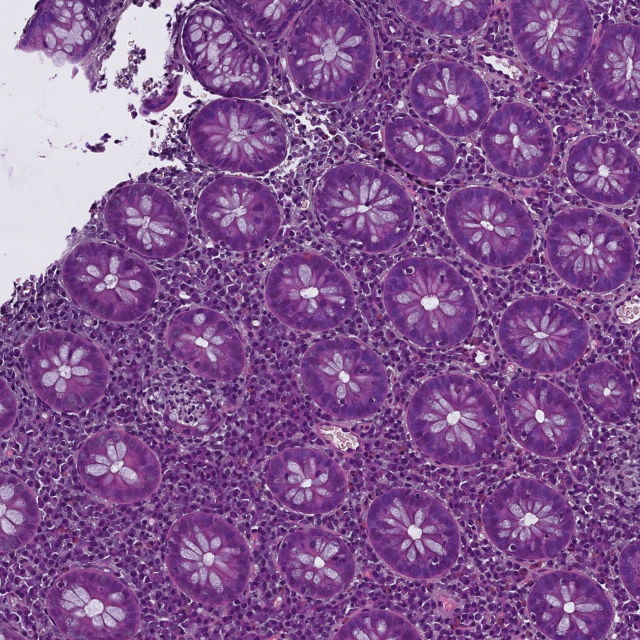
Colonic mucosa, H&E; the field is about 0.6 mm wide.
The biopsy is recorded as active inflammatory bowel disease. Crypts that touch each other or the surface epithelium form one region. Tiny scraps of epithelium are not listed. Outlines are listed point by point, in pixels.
Epithelium:
19,49 62,56 70,62 81,61 95,45 114,0 40,0 23,31
342,1 317,0 307,9 308,0 219,0 217,10 190,12 179,24 181,31 164,67 168,82 164,92 142,99 139,111 148,115 166,107 181,77 171,72 185,70 219,96 190,128 199,157 234,172 260,173 277,166 287,154 287,134 269,110 252,101 266,88 270,69 242,24 271,42 295,21 287,48 291,76 309,97 337,102 364,84 374,59 368,27
386,128 388,152 418,177 434,181 453,168 456,156 452,145 430,127 415,119 400,118
394,1 407,18 430,32 460,37 471,34 487,19 494,0
414,76 409,89 412,105 440,130 465,138 486,124 482,145 498,170 524,179 547,167 554,148 553,137 535,110 512,103 489,117 490,100 485,83 473,70 454,61 432,62
513,0 511,32 524,59 558,82 579,73 594,34 594,22 584,1
620,23 611,26 597,46 591,82 611,106 633,112 639,110 639,28
66,258 62,269 65,287 74,300 95,315 127,322 148,310 156,283 141,261 97,242 85,242
119,187 109,199 105,210 105,219 111,231 130,247 153,260 165,259 178,253 187,239 188,225 174,202 151,185
218,178 200,198 198,217 207,234 239,251 251,251 272,240 281,211 269,189 243,177
291,255 279,262 267,279 266,298 270,308 285,323 301,331 321,332 337,326 351,313 355,302 349,282 319,255
324,177 314,196 314,207 334,236 358,242 376,253 391,249 409,236 414,220 405,189 389,175 366,165 346,164
453,196 446,209 447,224 456,242 472,257 502,268 528,254 535,231 529,214 518,203 489,187 471,187
562,213 547,233 547,256 557,273 568,283 593,293 609,292 623,283 635,257 626,229 614,218 594,210 574,209
582,140 566,163 572,186 584,197 607,205 622,204 632,197 639,185 635,156 614,140 602,137
0,377 0,434 1,434 13,422 17,411 17,403 13,393
37,334 25,348 35,391 61,411 76,412 93,404 102,395 109,375 98,348 71,333
172,322 167,341 178,359 215,380 226,381 240,374 246,361 242,339 224,317 206,308 194,308
320,342 308,352 301,365 302,381 313,399 341,420 372,415 384,402 388,390 388,378 379,358 351,339
400,262 383,289 397,329 426,347 448,347 473,331 478,310 469,285 440,260 415,257
449,373 418,390 407,423 416,445 431,458 466,467 493,449 501,425 488,390 466,375
513,304 503,315 498,337 506,354 519,365 553,374 584,354 589,331 574,312 549,297 527,297
513,382 501,396 515,439 525,448 550,458 571,452 584,430 580,413 572,401 545,380
600,362 582,373 579,378 579,390 583,400 603,421 613,424 630,414 635,395 632,385 620,369 609,362
0,472 0,553 18,549 34,535 40,514 29,489 17,478
82,447 78,455 79,474 100,496 111,501 131,502 147,497 157,487 159,464 151,452 121,430 101,433
273,460 266,482 276,499 290,509 318,515 336,508 344,500 347,490 344,474 321,451 298,448
381,496 367,516 369,537 378,553 408,577 443,575 460,547 458,528 445,508 429,495 409,489 392,489
511,481 484,508 482,523 487,535 497,547 520,560 554,556 573,534 575,520 570,508 557,492 539,482
52,588 48,610 56,626 70,639 129,639 139,626 135,597 123,583 106,573 75,570
189,515 171,531 168,570 175,582 194,598 222,605 246,587 251,573 250,552 242,536 222,519 204,513
293,532 278,555 280,569 291,587 321,599 344,591 356,570 354,557 344,541 319,528
335,638 422,639 416,630 403,618 393,613 377,610 367,610 358,614 339,631
535,584 528,599 528,610 546,635 552,639 600,639 607,633 614,617 613,607 606,593 590,579 559,570 546,574
629,545 621,554 620,574 627,589 639,601 639,541
Epithelium makes up about 45% of the tissue, in 35 regions, 12 cut by the border.